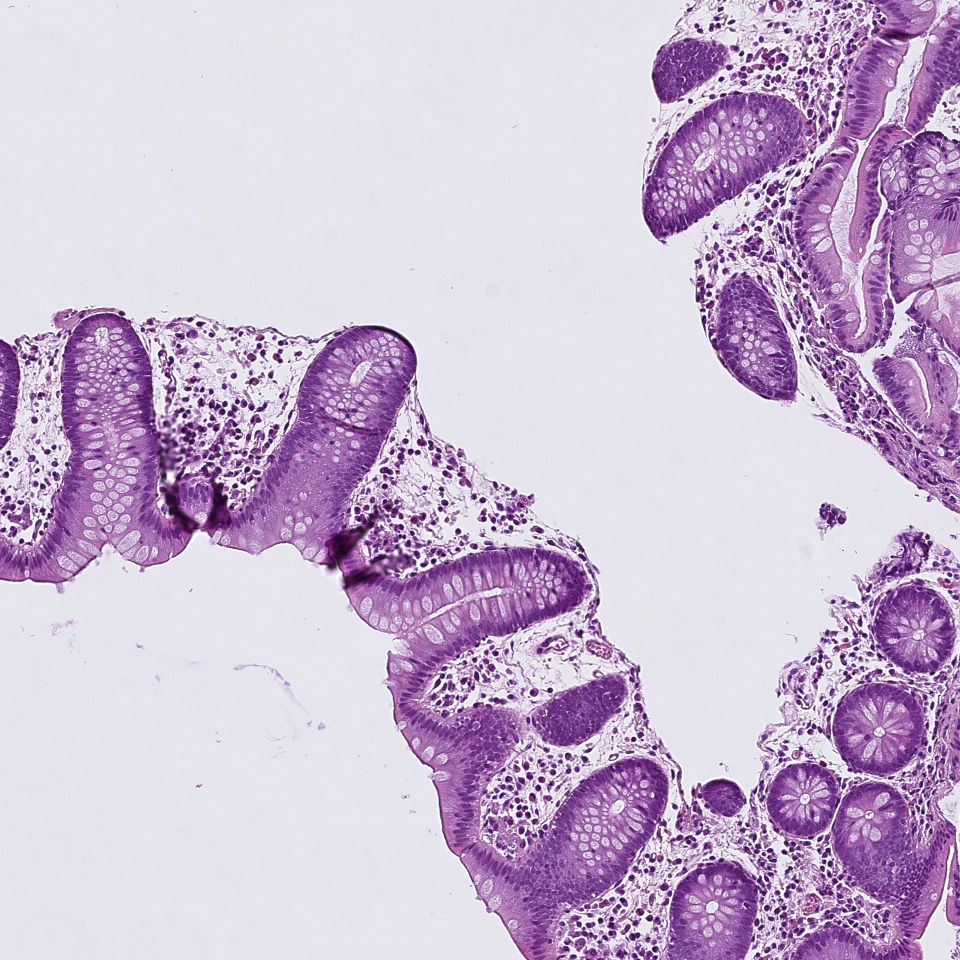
Colonic mucosa, H&E; the field is about 0.9 mm wide.
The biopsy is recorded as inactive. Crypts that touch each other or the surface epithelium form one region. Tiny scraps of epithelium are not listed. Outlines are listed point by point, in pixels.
Epithelium makes up about 55% of the tissue, in 13 regions, 7 cut by the border.
Epithelium:
779,95 751,92 692,116 662,152 643,196 651,231 667,238 785,162 803,140 805,118
727,48 716,41 695,38 667,47 659,54 652,72 659,99 669,104 706,83 724,66
867,0 888,25 853,66 794,236 840,348 864,355 889,336 893,301 914,293 906,313 959,362 959,304 942,312 935,258 959,252 959,141 924,130 959,83 959,10 939,18 939,0; excluding 859,141 862,141 866,146 857,167 856,195 853,216 849,226 848,244 850,251 849,258 852,262 859,263 864,255 866,254 867,244 871,237 873,224 877,218 879,219 876,229 876,235 873,241 874,248 868,254 867,262 864,267 862,275 862,291 865,314 863,317 861,316 859,304 855,294 855,289 850,279 844,273 844,263 836,245 835,236 833,232 833,212 836,209 835,207 839,200 840,193 844,186 844,182 849,177 850,170 859,151 858,144; excluding 931,36 933,40 926,43 921,67 911,89 906,116 892,124 882,125 880,122 885,114 886,98 897,85 898,70 909,50 910,41 925,35
0,339 0,451 15,426 22,376 13,348
84,319 63,354 61,416 71,454 53,520 26,548 2,534 0,519 0,580 61,584 106,544 131,534 138,538 130,560 149,567 180,554 197,531 246,552 291,544 340,571 359,618 404,643 386,666 393,716 412,753 433,772 449,848 526,959 565,959 557,950 561,917 628,873 667,804 668,778 645,757 595,771 518,859 506,859 481,837 484,788 527,731 559,747 597,734 619,711 625,682 603,675 529,716 485,705 442,717 425,696 443,665 482,640 574,609 588,589 580,565 552,550 515,547 394,579 365,557 350,525 351,497 376,463 418,363 412,344 380,325 353,328 310,365 295,421 246,504 232,511 220,485 190,481 166,489 160,507 163,450 148,353 125,318 106,312
731,279 719,297 715,345 723,363 763,398 792,400 798,389 798,365 777,305 749,276
877,359 876,379 905,424 930,446 955,445 959,377 951,364 941,361 936,350 915,355 916,367 895,356
903,587 881,603 873,631 885,655 896,665 915,674 930,674 953,653 957,637 954,618 948,604 935,591
782,770 767,799 773,820 798,837 816,835 833,822 835,853 859,886 889,905 894,917 888,943 876,944 828,925 809,935 792,959 922,959 919,940 945,889 945,915 959,928 959,820 958,827 948,820 938,823 930,840 917,846 909,834 907,804 897,790 880,782 866,783 841,799 835,777 820,765 796,763
873,684 859,687 841,700 832,733 846,762 860,771 881,776 903,769 914,758 926,738 925,717 918,702 904,689
959,702 951,710 948,723 950,771 955,777 959,776
742,867 726,861 708,864 678,885 669,911 665,959 745,959 759,898
709,782 702,790 702,797 710,810 727,818 736,815 745,803 744,794 738,785 726,779 716,779